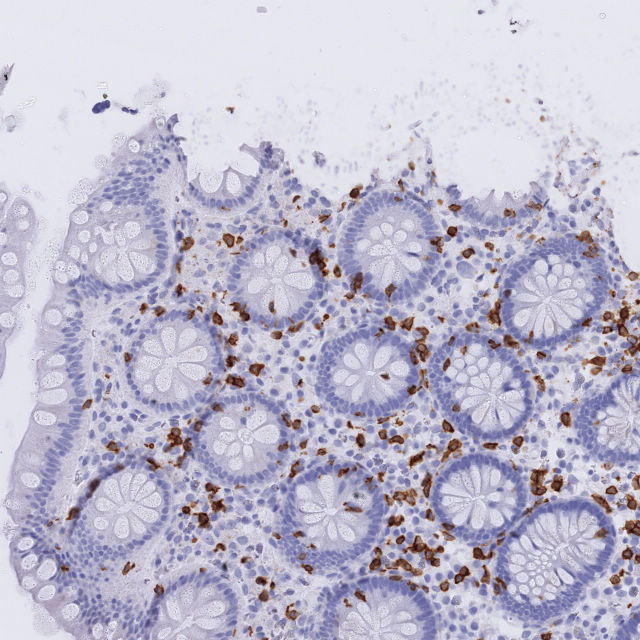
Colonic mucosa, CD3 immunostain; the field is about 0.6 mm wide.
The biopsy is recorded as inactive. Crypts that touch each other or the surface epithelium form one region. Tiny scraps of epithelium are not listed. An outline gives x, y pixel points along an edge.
Epithelium:
177,113 153,118 78,193 86,198 46,260 50,296 34,341 41,353 34,368 40,398 9,472 8,562 20,588 73,639 240,639 241,597 225,576 205,566 156,585 150,598 129,577 131,562 164,532 174,506 170,475 153,455 135,451 102,468 64,508 93,410 92,322 167,273 174,185 190,204 227,216 255,201 285,160 269,140 243,143 238,149 258,163 256,173 229,166 219,187 206,190 200,171 188,179 181,146 187,138 174,132
0,184 0,382 7,345 20,330 19,309 29,290 29,256 40,230 32,204 20,196 13,199
264,229 223,264 223,299 243,325 291,334 327,295 327,255 320,241 301,229
405,189 383,189 360,201 337,246 336,267 350,290 384,309 410,304 427,291 444,255 445,236 433,205
550,202 548,188 537,180 529,184 527,192 516,195 514,192 507,191 500,199 496,198 493,191 484,197 472,195 463,198 463,191 455,182 451,182 443,188 446,204 454,216 471,225 478,225 492,231 510,230 539,216
587,232 544,238 509,265 497,305 506,331 525,347 542,351 578,343 609,302 610,266
192,307 156,312 123,355 130,397 164,418 197,409 219,382 226,358 224,333
313,367 317,398 353,422 391,419 412,401 424,376 443,416 476,442 511,440 535,411 525,364 499,340 475,330 454,333 424,364 415,346 392,329 361,327 326,341
636,367 623,370 604,389 585,397 574,413 578,445 593,463 605,468 639,464
256,389 222,395 189,428 187,439 196,462 223,487 239,491 263,487 275,481 291,460 291,416 272,396
356,462 331,459 288,487 270,543 293,569 311,576 361,561 378,542 390,500
444,467 429,497 434,518 464,544 498,542 492,588 517,621 544,625 571,612 611,565 618,530 598,504 561,498 526,513 527,480 510,460 473,452
440,618 413,581 398,574 364,576 325,594 309,639 439,639
639,610 633,613 626,621 621,622 614,635 610,639 639,639
Epithelium makes up about 60% of the tissue, in 14 regions, 5 cut by the border.